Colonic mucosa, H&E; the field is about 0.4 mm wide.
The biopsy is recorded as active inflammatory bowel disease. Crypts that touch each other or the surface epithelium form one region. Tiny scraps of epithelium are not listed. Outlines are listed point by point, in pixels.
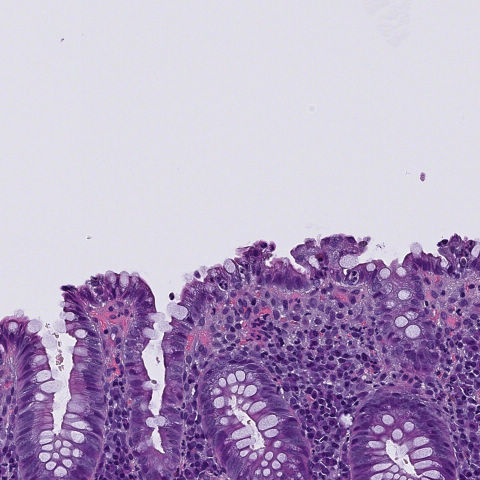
Epithelium makes up about 55% of the tissue, in 3 regions, 3 cut by the border.
Epithelium:
(477, 242) (455, 234) (437, 244) (436, 255) (410, 253) (388, 264) (374, 259) (354, 267) (345, 267) (342, 260) (360, 252) (367, 242) (357, 243) (351, 236) (326, 237) (318, 244) (309, 241) (294, 252) (292, 261) (273, 258) (273, 243) (259, 241) (240, 248) (239, 258) (211, 270) (202, 280) (194, 280) (182, 292) (177, 306) (183, 314) (170, 317) (169, 329) (160, 344) (164, 385) (156, 414) (152, 410) (154, 389) (143, 357) (158, 314) (149, 285) (136, 274) (109, 272) (78, 288) (63, 286) (65, 330) (75, 341) (71, 348) (69, 400) (57, 432) (55, 393) (46, 388) (54, 378) (39, 333) (24, 316) (10, 315) (0, 323) (0, 363) (10, 360) (16, 374) (13, 420) (23, 479) (90, 479) (105, 411) (104, 342) (89, 315) (90, 309) (110, 300) (130, 306) (124, 343) (131, 404) (130, 444) (145, 479) (171, 479) (180, 464) (180, 406) (189, 391) (186, 353) (199, 320) (225, 291) (242, 282) (293, 292) (308, 290) (327, 279) (365, 286) (393, 357) (405, 368) (424, 374) (439, 360) (440, 341) (432, 315) (424, 305) (425, 285) (434, 278) (467, 273) (479, 276)
(219, 355) (201, 378) (199, 406) (229, 477) (310, 479) (308, 445) (268, 372) (252, 356)
(359, 410) (349, 448) (353, 479) (455, 479) (446, 426) (426, 405) (400, 392) (379, 392)